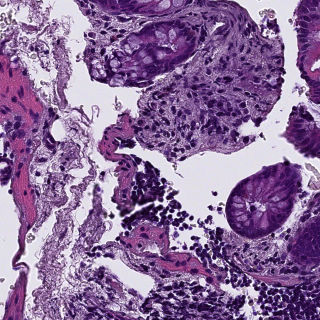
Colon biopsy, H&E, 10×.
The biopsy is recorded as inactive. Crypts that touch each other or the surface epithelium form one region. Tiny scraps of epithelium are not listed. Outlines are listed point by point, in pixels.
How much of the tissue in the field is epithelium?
About 15%.
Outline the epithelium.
(92, 0) (105, 11) (140, 15) (155, 20) (140, 31) (131, 33) (106, 56) (94, 62) (89, 75) (99, 83) (111, 88) (143, 88) (150, 85) (156, 76) (173, 70) (195, 52) (198, 44) (195, 32) (186, 22) (176, 17) (193, 0)
(297, 107) (288, 121) (286, 137) (299, 152) (309, 158) (319, 159) (319, 123) (304, 107)
(299, 0) (295, 24) (297, 66) (311, 101) (319, 105) (319, 65) (314, 65) (319, 60) (319, 0)
(294, 165) (282, 162) (265, 167) (234, 188) (227, 200) (226, 219) (236, 233) (255, 240) (277, 231) (288, 220) (303, 182)
(319, 217) (298, 232) (290, 248) (294, 261) (302, 266) (314, 266) (319, 263)